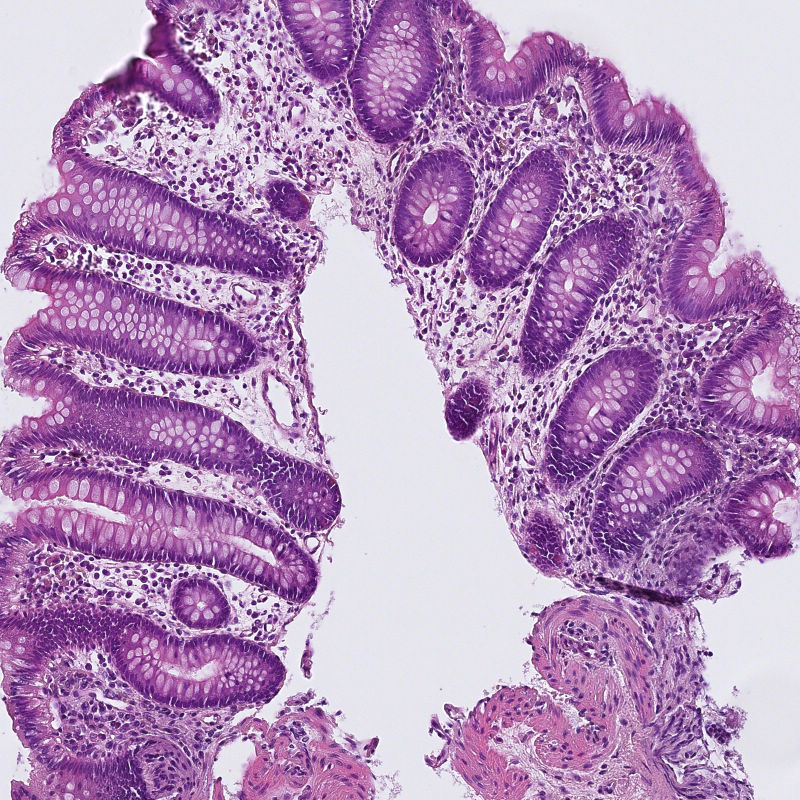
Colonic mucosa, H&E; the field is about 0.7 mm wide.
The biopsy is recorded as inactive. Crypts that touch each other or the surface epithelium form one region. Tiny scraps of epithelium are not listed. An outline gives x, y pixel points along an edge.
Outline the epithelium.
(237, 0) (147, 1) (155, 22) (145, 57) (86, 90) (58, 123) (52, 148) (59, 187) (21, 216) (5, 260) (14, 282) (26, 276) (23, 288) (49, 301) (4, 350) (7, 380) (48, 404) (38, 416) (26, 416) (0, 446) (1, 489) (30, 505) (0, 526) (2, 688) (33, 766) (26, 783) (12, 786) (11, 799) (139, 799) (145, 782) (135, 753) (85, 759) (58, 742) (40, 689) (58, 655) (103, 648) (139, 693) (180, 710) (256, 705) (273, 698) (286, 677) (274, 653) (232, 634) (180, 637) (138, 614) (93, 604) (21, 606) (14, 599) (16, 574) (36, 547) (57, 544) (120, 563) (211, 567) (298, 604) (312, 597) (320, 577) (293, 537) (229, 500) (108, 471) (40, 469) (37, 455) (84, 445) (134, 462) (172, 461) (233, 476) (309, 533) (327, 529) (342, 508) (339, 486) (327, 472) (267, 447) (223, 413) (123, 386) (92, 386) (42, 358) (46, 348) (64, 344) (143, 369) (214, 379) (259, 363) (262, 352) (252, 334) (219, 312) (94, 271) (54, 266) (41, 256) (47, 236) (66, 235) (265, 283) (293, 275) (287, 252) (257, 227) (105, 165) (85, 148) (91, 126) (135, 93) (151, 93) (199, 121) (219, 117) (219, 93) (179, 46) (177, 24) (190, 6) (221, 13); excluding (71, 502) (81, 501) (87, 503) (94, 503) (98, 506) (106, 507) (114, 512) (123, 514) (125, 516) (126, 521) (123, 523) (113, 520) (108, 520) (101, 515) (97, 515) (91, 512) (86, 508) (78, 509) (74, 507) (71, 504)
(277, 0) (313, 78) (332, 82) (354, 61) (349, 73) (354, 111) (363, 130) (381, 145) (395, 145) (410, 134) (442, 65) (439, 24) (456, 29) (464, 39) (467, 87) (482, 103) (510, 107) (571, 78) (605, 144) (652, 156) (666, 166) (687, 209) (662, 276) (664, 308) (690, 323) (734, 315) (752, 318) (703, 380) (700, 406) (729, 428) (799, 446) (799, 307) (754, 258) (736, 260) (717, 275) (709, 271) (726, 229) (725, 214) (693, 129) (674, 106) (659, 99) (634, 101) (615, 66) (551, 30) (534, 33) (507, 60) (496, 26) (467, 0) (380, 0) (359, 47) (351, 0); excluding (771, 367) (772, 372) (770, 375) (770, 382) (772, 389) (777, 395) (775, 397) (770, 397) (766, 400) (760, 397) (755, 397) (751, 391) (753, 378) (757, 375) (762, 374) (767, 367)
(273, 180) (266, 191) (266, 197) (272, 208) (282, 217) (293, 222) (305, 219) (311, 209) (308, 199) (291, 182) (283, 179)
(449, 149) (429, 153) (412, 166) (396, 199) (394, 240) (401, 254) (418, 267) (442, 263) (453, 254) (474, 205) (471, 169)
(550, 147) (537, 149) (515, 169) (471, 241) (466, 273) (482, 290) (509, 286) (547, 236) (566, 185) (564, 166)
(626, 220) (598, 218) (566, 237) (552, 252) (534, 288) (521, 332) (519, 365) (526, 376) (541, 378) (565, 359) (598, 300) (629, 267) (636, 241)
(480, 378) (464, 382) (445, 405) (447, 427) (453, 436) (462, 440) (475, 433) (489, 409) (492, 396) (487, 383)
(647, 351) (608, 352) (565, 395) (549, 426) (540, 467) (554, 490) (566, 492) (584, 479) (654, 399) (661, 369)
(538, 510) (526, 527) (525, 550) (531, 563) (550, 575) (558, 571) (564, 561) (563, 529) (553, 515)
(713, 446) (692, 433) (661, 430) (621, 453) (596, 494) (590, 524) (604, 564) (617, 570) (639, 559) (665, 515) (715, 484) (725, 464)
(784, 468) (766, 470) (740, 484) (723, 511) (725, 525) (734, 537) (755, 555) (767, 559) (785, 556) (793, 545) (790, 530) (775, 517) (776, 506) (797, 487) (794, 474)
(181, 581) (172, 593) (171, 605) (182, 623) (197, 630) (211, 630) (230, 618) (231, 607) (227, 597) (215, 584) (197, 576)
(722, 529) (707, 526) (675, 554) (673, 577) (680, 587) (692, 585) (702, 576) (708, 564) (726, 551) (729, 539)
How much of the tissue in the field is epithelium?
About 45%.